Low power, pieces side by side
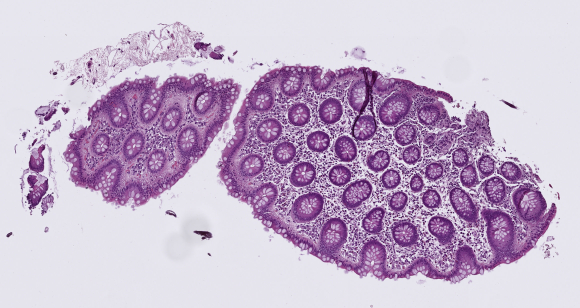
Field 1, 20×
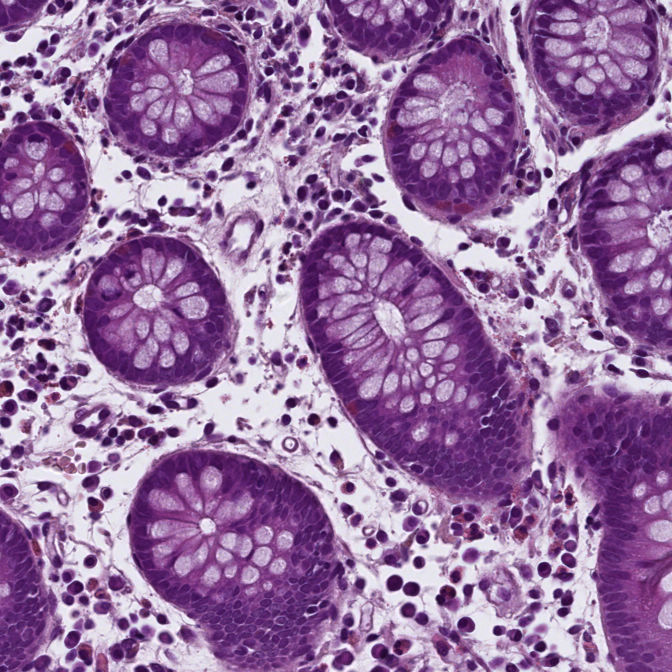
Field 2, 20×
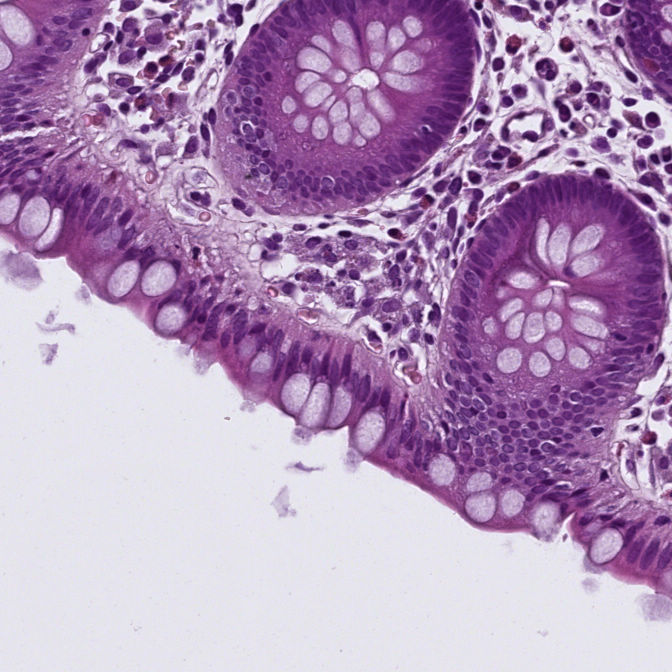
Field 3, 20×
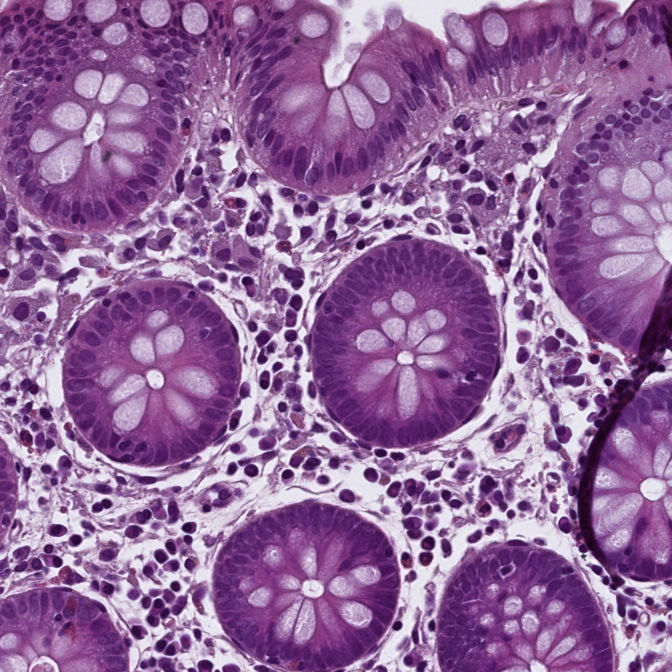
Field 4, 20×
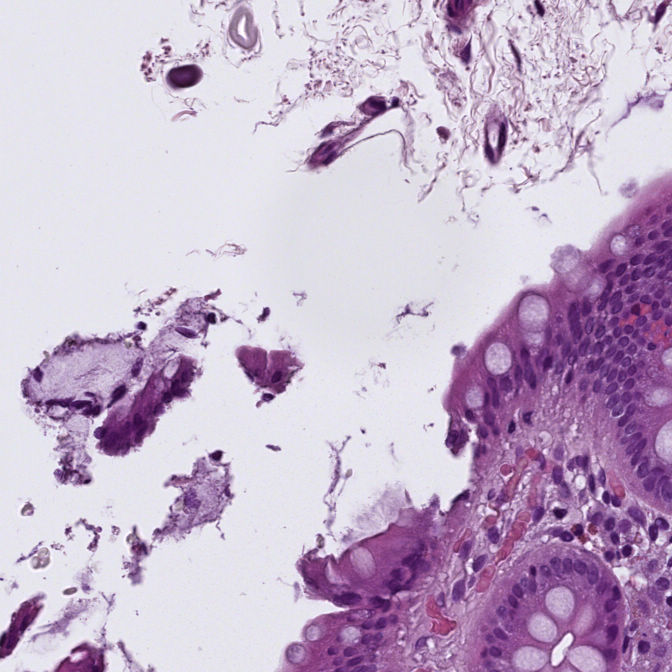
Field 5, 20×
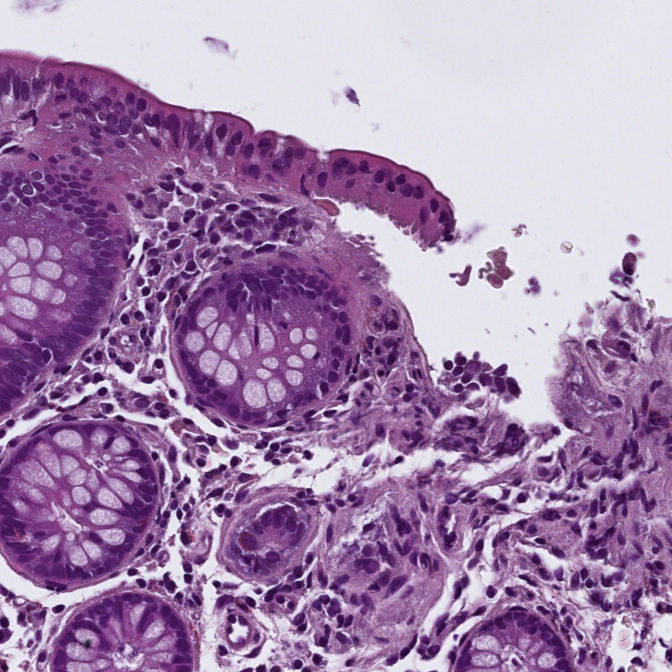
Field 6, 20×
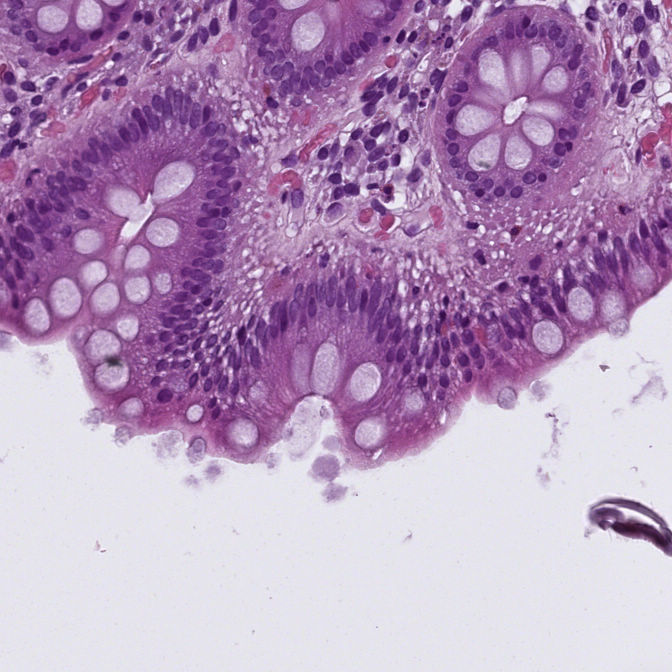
Endoscopic colon biopsy, H&E.
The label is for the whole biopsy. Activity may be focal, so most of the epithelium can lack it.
Colonic mucosa without active inflammation.